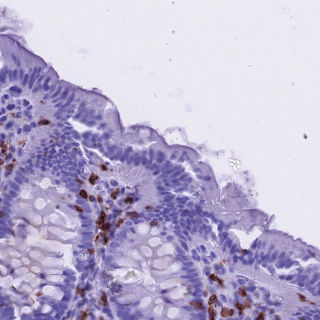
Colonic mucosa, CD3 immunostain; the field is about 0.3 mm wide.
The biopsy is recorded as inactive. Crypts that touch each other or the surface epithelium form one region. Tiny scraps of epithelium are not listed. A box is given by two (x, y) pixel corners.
Epithelium:
(0, 5)-(319, 319)
Epithelium makes up about 75% of the tissue, in 1 region, 1 cut by the border.